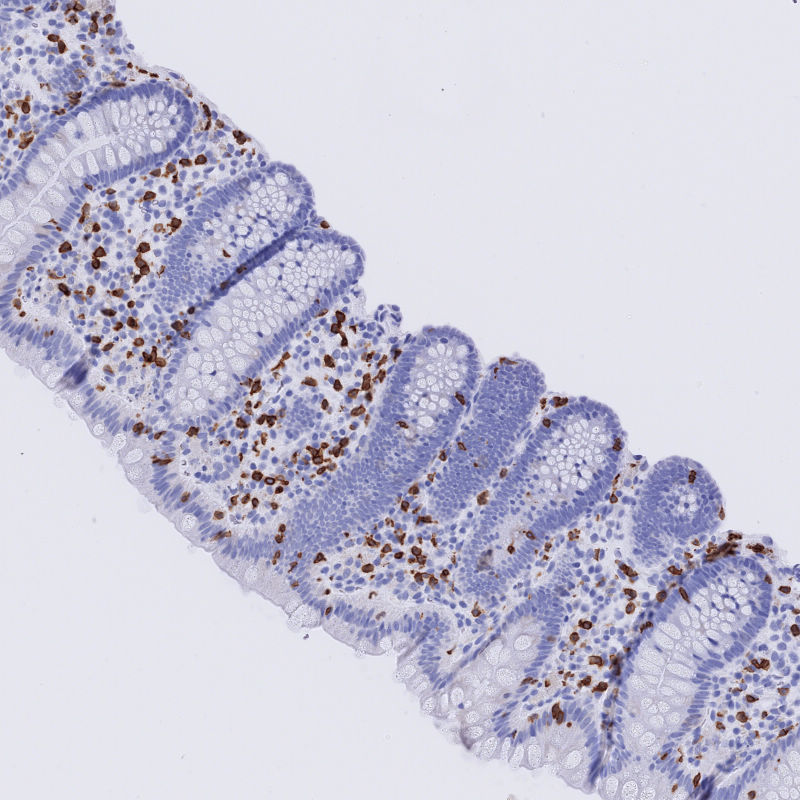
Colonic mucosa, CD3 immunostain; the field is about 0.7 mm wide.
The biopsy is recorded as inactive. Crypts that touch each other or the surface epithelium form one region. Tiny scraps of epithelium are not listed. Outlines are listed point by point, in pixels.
Epithelium:
36,136 0,183 0,347 108,447 124,442 116,454 128,482 243,592 355,651 395,651 398,676 434,727 447,727 478,758 512,759 520,746 521,768 549,765 567,786 602,799 799,799 799,725 727,780 692,769 685,752 720,673 771,618 775,588 754,557 717,551 662,597 625,647 600,714 590,698 567,695 524,720 522,701 568,620 572,575 563,566 456,661 457,630 443,611 398,610 323,583 318,571 387,515 457,437 483,376 479,349 458,328 428,326 412,339 368,432 325,488 296,502 275,529 232,527 182,473 183,440 204,439 245,405 293,343 352,293 365,251 349,235 306,228 315,192 290,163 260,165 212,187 163,249 153,303 167,315 189,313 158,326 173,351 154,403 130,408 93,378 71,331 25,310 22,282 66,241 94,194 165,164 188,140 197,113 183,91 153,79 95,92
532,363 506,359 487,378 477,399 472,427 458,444 429,501 437,519 455,519 513,452 546,390 543,374
310,396 301,396 295,400 284,416 283,435 291,442 295,442 308,433 319,419 319,404
611,408 583,397 562,404 528,438 465,546 459,582 466,595 496,604 539,551 611,488 626,438
691,458 674,456 661,461 645,482 630,527 632,554 639,563 659,563 669,556 674,543 710,532 720,521 721,492 711,475
Epithelium makes up about 60% of the tissue, in 5 regions, 1 cut by the border.